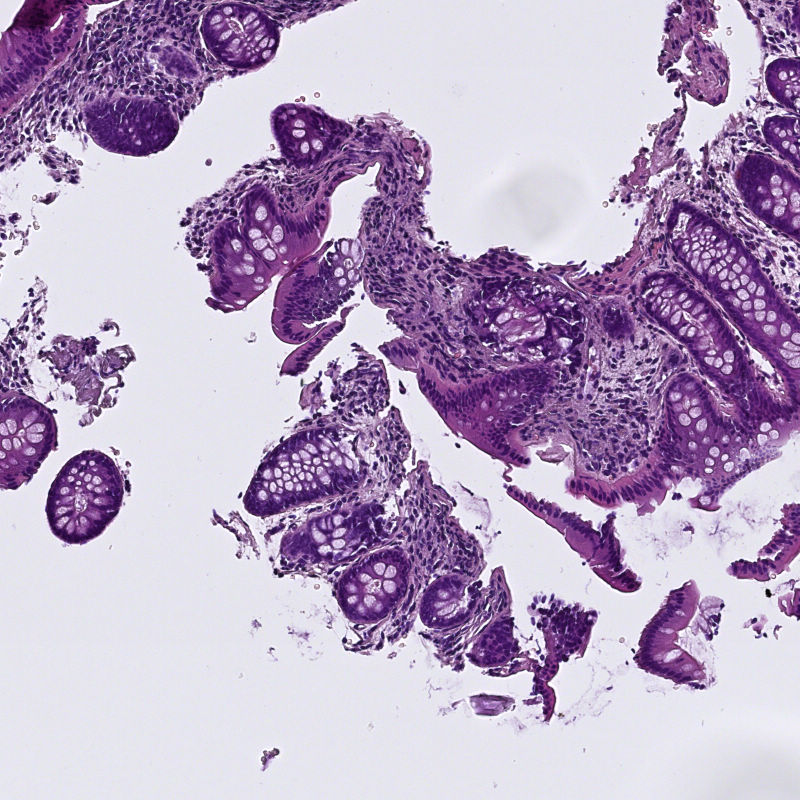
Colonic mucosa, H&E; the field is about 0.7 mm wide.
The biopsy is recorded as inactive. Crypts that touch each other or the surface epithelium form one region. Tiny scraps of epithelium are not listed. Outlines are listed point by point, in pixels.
Epithelium makes up about 45% of the tissue, in 24 regions, 8 cut by the border.
Epithelium:
120,0 26,0 0,42 0,119 78,44 90,6
84,110 89,134 112,153 144,157 167,148 178,131 168,109 147,99 101,97
150,51 150,56 153,61 161,69 175,78 190,81 199,75 197,67 190,58 170,45 159,44 154,46
206,12 201,26 204,40 212,53 229,67 252,71 276,56 280,33 276,24 260,9 240,2 215,4
272,115 272,130 281,153 301,170 327,160 349,133 342,121 304,105 284,104
768,118 762,128 765,139 783,158 799,169 799,116 775,115
779,58 766,70 766,86 781,105 799,113 799,58
337,173 300,212 282,210 269,191 254,189 242,200 240,217 222,223 211,238 214,272 205,302 214,310 242,310 279,276 271,323 281,341 295,346 281,369 291,377 304,373 343,330 349,307 339,321 325,320 364,277 364,247 356,248 347,238 322,242 331,197 340,182 357,174
687,202 676,204 666,219 667,245 772,365 779,385 771,390 755,374 726,321 705,296 673,273 648,274 639,290 645,313 687,349 730,407 723,412 690,373 676,376 663,395 661,434 639,469 615,481 576,471 565,481 568,493 604,509 633,503 645,514 668,491 691,480 700,485 691,500 694,507 713,510 728,490 799,433 799,317 742,241
749,156 734,177 742,199 756,217 799,242 799,178 765,155
534,275 492,280 475,289 464,307 487,346 504,358 528,362 527,366 469,384 451,384 427,363 423,349 407,338 397,338 379,349 390,364 415,374 421,393 454,434 518,468 530,460 519,440 521,426 543,404 554,383 544,364 572,374 581,364 586,340 575,305 550,282
603,302 600,306 599,315 600,325 605,333 617,341 627,337 632,332 633,320 626,307 615,301
0,392 0,487 13,490 37,472 58,432 54,419 40,403 16,393
96,450 73,457 49,490 47,521 52,532 67,543 81,545 98,537 122,504 124,486 119,469 111,458
368,464 338,427 303,430 265,458 247,489 244,505 251,514 266,518 327,500 361,485 368,475
394,527 382,518 382,506 369,503 316,516 288,533 280,546 293,557 335,565 387,538
508,489 513,498 559,532 597,576 622,593 633,593 640,588 636,574 624,562 625,553 616,536 612,518 594,528 590,521 554,502 538,499 529,491 513,487
799,503 793,503 784,509 779,522 781,527 769,543 757,553 755,560 741,559 730,566 732,575 741,580 763,582 782,573 799,554
403,552 386,549 374,553 343,574 337,585 337,600 348,618 372,624 397,608 412,576 411,563
461,576 448,575 434,582 425,592 420,613 427,626 448,630 459,627 472,616 479,591
511,617 499,617 480,634 469,654 473,663 483,668 495,668 505,665 515,656 519,645 514,636 515,622
541,591 539,595 532,597 532,602 526,608 531,624 542,632 547,653 532,667 533,694 542,696 543,713 549,720 557,699 555,690 549,683 557,674 561,662 568,661 571,655 585,654 599,613 595,609 586,610 578,602 566,603 553,592 548,596
689,582 668,596 644,629 639,650 633,658 639,667 652,674 694,687 705,680 703,665 681,644 681,633 696,612 700,599 696,586
796,588 791,593 781,596 778,599 778,607 786,616 794,617 799,621 799,588